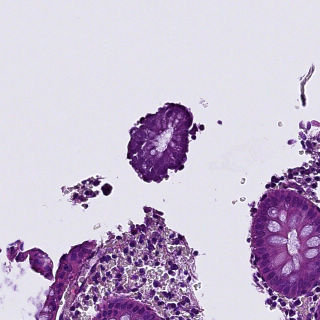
Colonic mucosa, H&E; the field is about 0.3 mm wide.
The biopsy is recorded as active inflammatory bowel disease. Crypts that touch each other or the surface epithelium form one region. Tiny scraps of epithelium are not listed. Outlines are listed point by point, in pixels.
Epithelium makes up about 40% of the tissue, in 4 regions, 3 cut by the border.
Epithelium:
180,104 169,104 148,115 131,136 128,158 146,181 160,181 186,161 194,118
96,240 87,240 73,246 61,256 56,265 50,256 39,248 25,251 20,241 16,246 8,248 8,257 12,261 19,263 28,261 34,272 50,282 44,301 38,305 35,319 57,319 66,287 82,273 89,259 96,253 98,248
279,189 262,200 255,215 252,254 262,279 295,298 319,282 319,210 299,194
93,318 163,319 146,305 125,297 117,297 108,300 99,308 97,314